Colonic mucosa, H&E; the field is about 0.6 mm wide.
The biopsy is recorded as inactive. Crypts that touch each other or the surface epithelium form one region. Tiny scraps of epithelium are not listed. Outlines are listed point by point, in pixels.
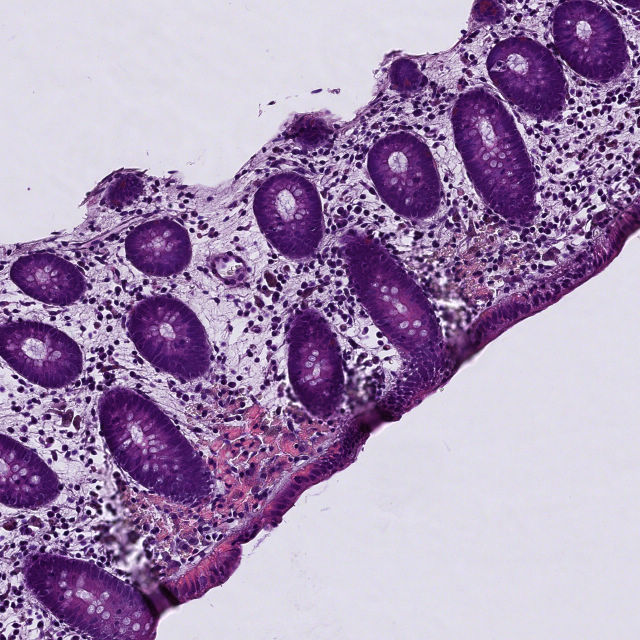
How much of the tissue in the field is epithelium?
About 40%.
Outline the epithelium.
302,115 292,124 289,136 308,148 315,148 327,140 331,134 331,129 322,118 314,114
402,58 392,65 389,79 392,87 400,93 412,94 423,88 426,80 416,64 408,58
463,94 452,110 455,145 473,186 486,204 509,220 532,220 538,211 536,174 512,116 482,88
478,0 473,9 473,16 477,21 491,25 497,25 504,21 506,9 501,3 496,0
497,43 486,58 486,69 500,92 530,115 544,120 558,115 568,93 558,61 544,46 525,37
565,1 552,17 553,37 558,51 584,77 600,83 616,80 624,72 630,59 620,24 607,10 594,2
13,265 12,281 40,302 65,307 85,292 86,282 78,268 58,255 38,251 21,257
639,197 602,237 570,257 551,276 497,303 467,330 444,343 434,310 416,282 377,242 355,236 344,249 350,278 376,326 404,358 405,370 396,385 371,409 350,420 322,453 292,474 265,507 222,546 182,575 144,592 91,562 39,554 23,567 27,587 59,619 92,639 154,639 163,614 226,582 238,568 244,546 261,532 276,527 306,491 348,467 373,433 401,419 510,328 603,271 639,230
138,174 124,174 109,187 105,201 110,207 116,209 128,206 141,196 143,182
169,218 144,222 125,240 127,257 148,275 166,277 180,273 191,259 193,247 187,231
284,171 258,187 253,211 268,241 287,258 301,260 313,255 323,239 323,207 310,180
390,134 371,149 367,172 382,200 409,219 429,218 438,211 443,194 437,165 420,139 406,132
0,327 0,356 33,384 59,389 82,372 82,352 57,328 37,320 18,320
140,303 129,317 128,334 144,358 158,371 183,381 205,376 211,369 211,348 196,314 166,295
300,311 295,316 288,338 289,380 300,401 311,413 320,417 329,416 337,410 345,397 341,349 327,320 315,310
0,433 0,503 18,510 33,510 51,503 60,491 54,471 35,451
107,393 99,406 100,429 116,463 171,503 206,504 211,473 178,427 144,396 125,388